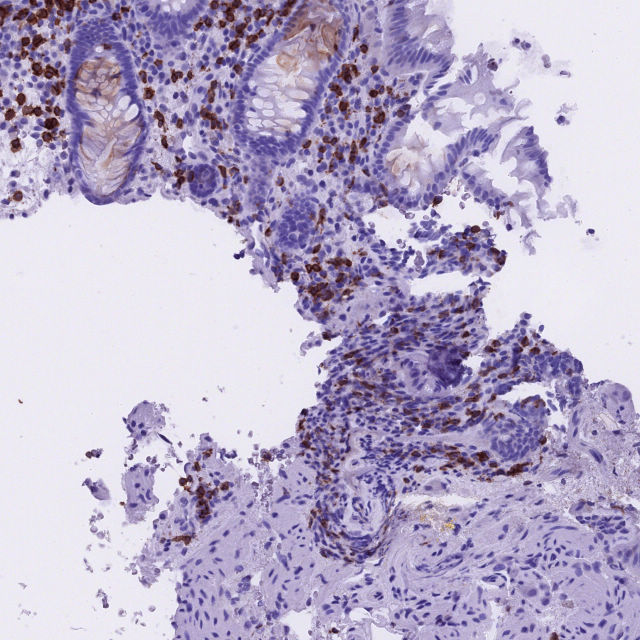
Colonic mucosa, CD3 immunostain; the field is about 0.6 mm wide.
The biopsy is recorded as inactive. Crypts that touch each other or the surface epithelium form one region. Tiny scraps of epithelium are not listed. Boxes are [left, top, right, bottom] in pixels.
Epithelium:
[65, 18, 151, 205]
[134, 0, 209, 40]
[230, 0, 354, 210]
[354, 51, 552, 227]
[382, 0, 455, 78]
[187, 164, 219, 199]
[274, 192, 317, 250]
[392, 351, 441, 399]
[480, 394, 548, 461]
[613, 537, 639, 576]
Epithelium makes up about 20% of the tissue, in 10 regions, 4 cut by the border.